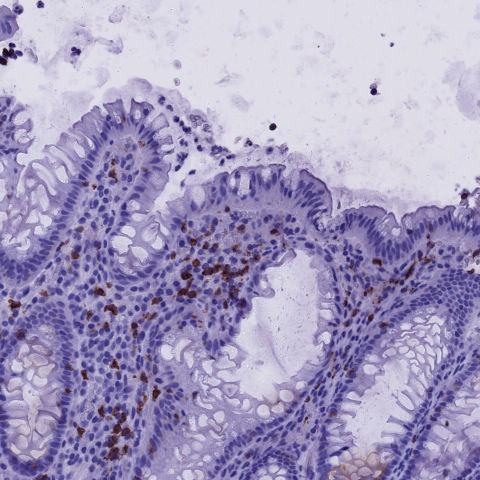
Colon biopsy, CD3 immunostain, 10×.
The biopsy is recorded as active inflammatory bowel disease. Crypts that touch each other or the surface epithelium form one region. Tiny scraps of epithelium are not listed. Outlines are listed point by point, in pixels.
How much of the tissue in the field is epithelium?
About 55%.
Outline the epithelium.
0,94 0,276 10,284 31,282 73,222 104,151 125,136 138,141 142,164 106,239 110,275 122,285 137,284 152,274 187,222 229,209 288,211 322,238 355,238 380,265 397,264 422,244 438,239 461,241 479,255 477,210 431,205 395,214 377,205 352,206 338,201 318,176 299,167 242,166 217,175 188,175 179,182 180,192 159,208 157,202 183,160 183,144 151,90 141,86 108,93 39,158 32,156 32,108
20,8 7,5 0,7 0,45 14,40 20,33 19,18 23,13
320,246 296,240 266,259 224,332 185,307 153,329 147,353 161,396 130,479 216,479 322,380 347,302; excluding 302,264 309,273 306,279 314,318 306,323 305,359 294,372 279,364 278,370 284,379 276,382 269,394 253,395 239,377 248,357 245,330 252,327 260,334 267,327 261,307 278,293 273,284 273,272
57,301 20,319 0,350 0,446 27,476 53,464 75,400 76,336
479,271 451,267 358,348 320,426 318,479 390,477 474,321; excluding 394,374 402,385 390,395 390,398 399,412 388,415 386,419 388,427 380,432 378,441 367,443 361,438 360,429 354,428 353,424 368,401 379,395 378,387 381,381 388,375
479,351 444,390 401,479 479,479
299,471 292,453 285,449 271,449 239,479 299,479